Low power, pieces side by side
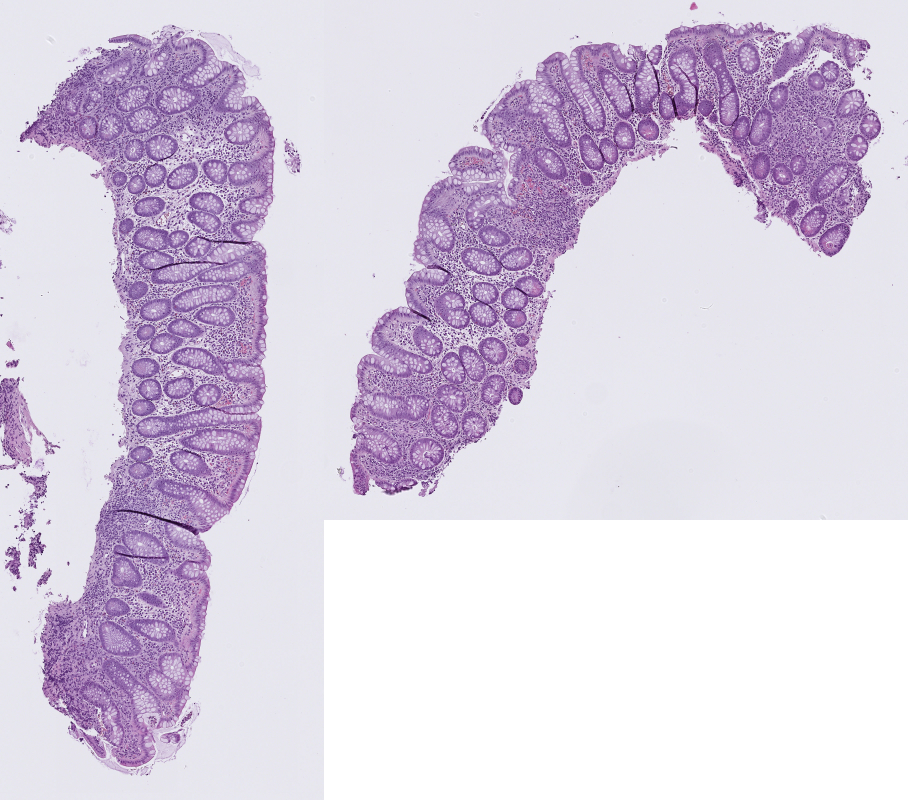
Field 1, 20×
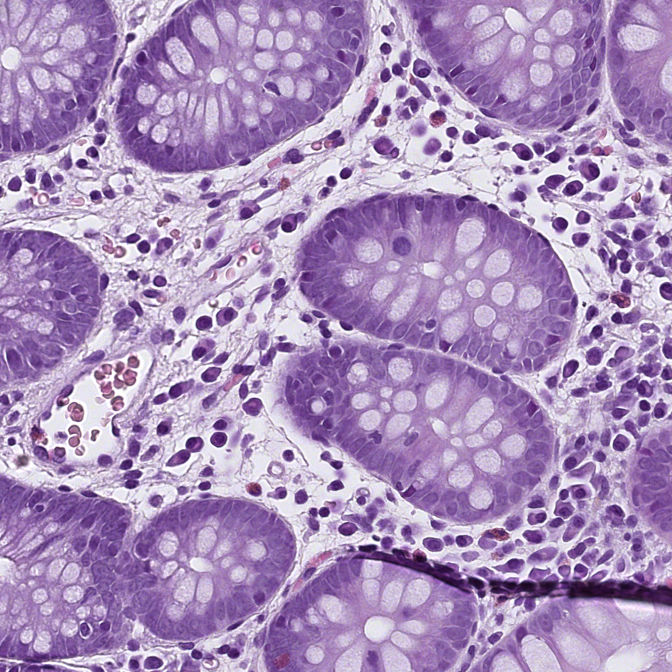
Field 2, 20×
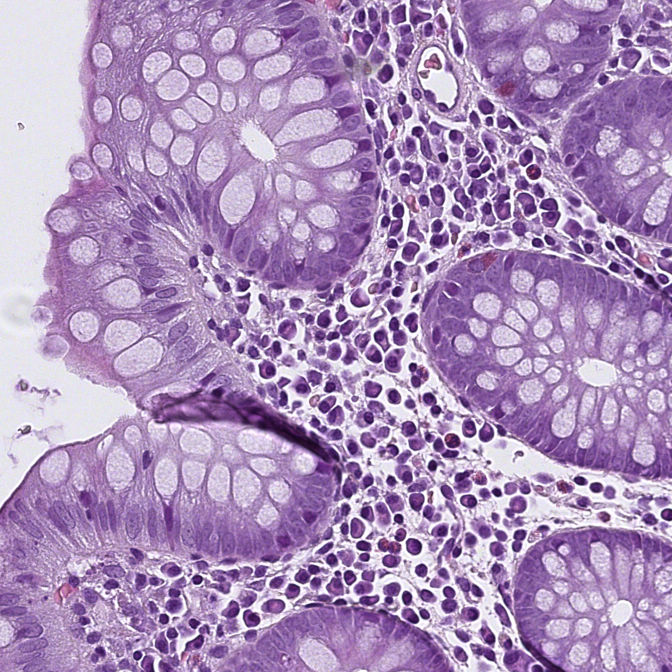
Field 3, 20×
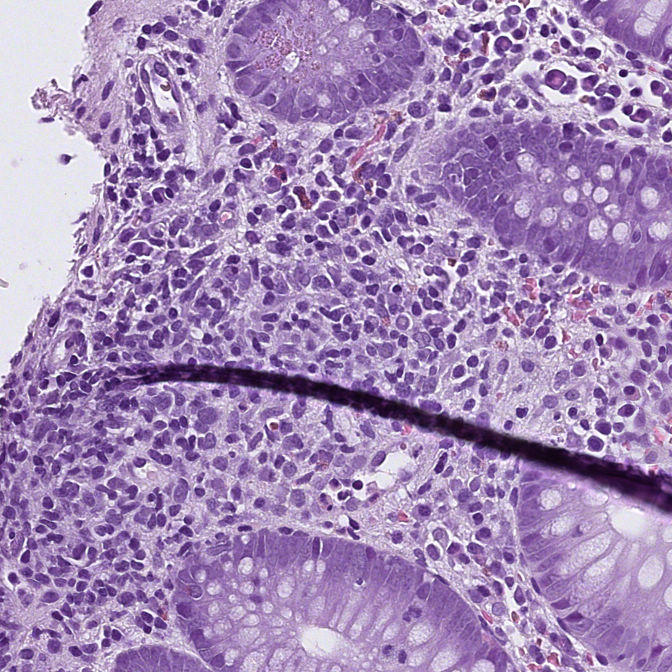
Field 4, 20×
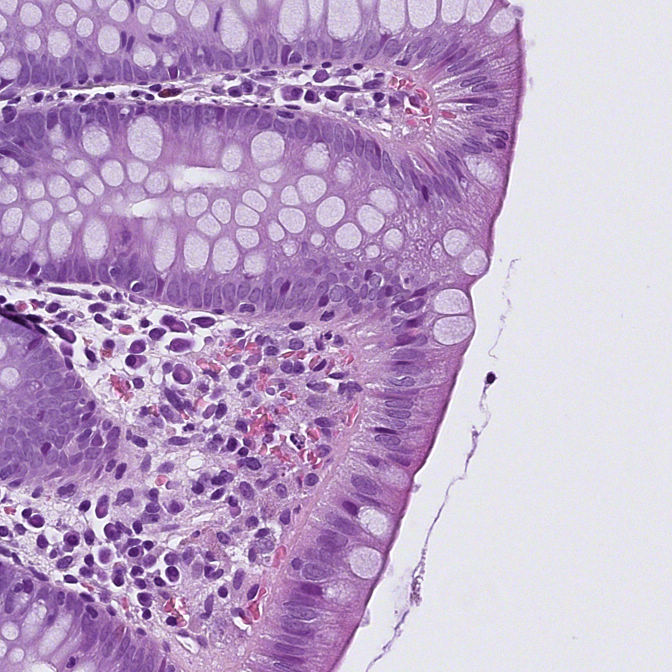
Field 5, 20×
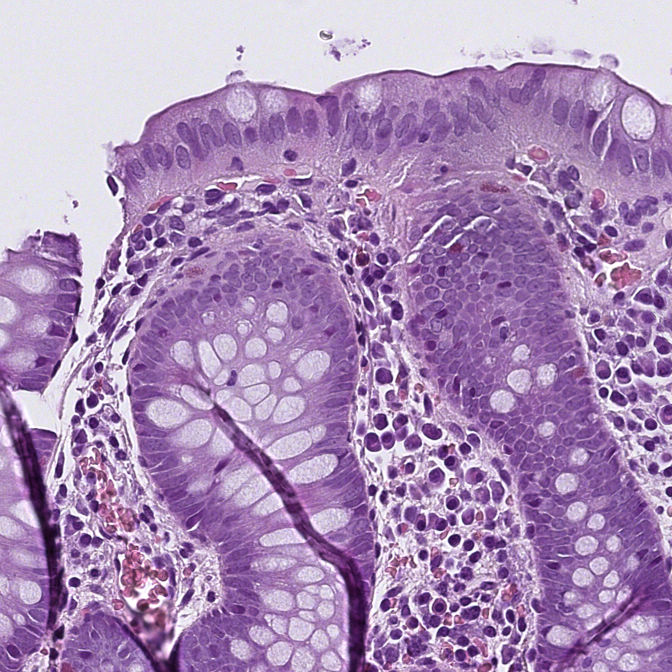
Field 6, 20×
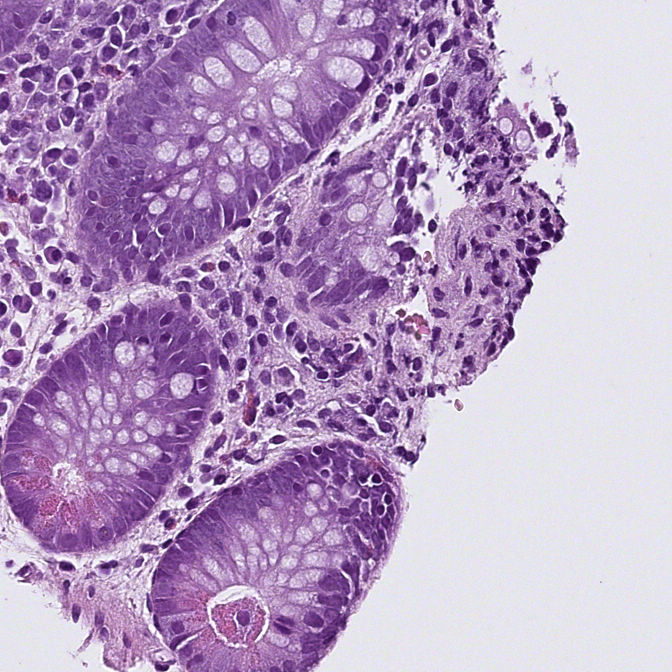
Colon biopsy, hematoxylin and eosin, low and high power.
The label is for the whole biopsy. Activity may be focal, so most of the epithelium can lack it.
Colonic mucosa without active inflammation.